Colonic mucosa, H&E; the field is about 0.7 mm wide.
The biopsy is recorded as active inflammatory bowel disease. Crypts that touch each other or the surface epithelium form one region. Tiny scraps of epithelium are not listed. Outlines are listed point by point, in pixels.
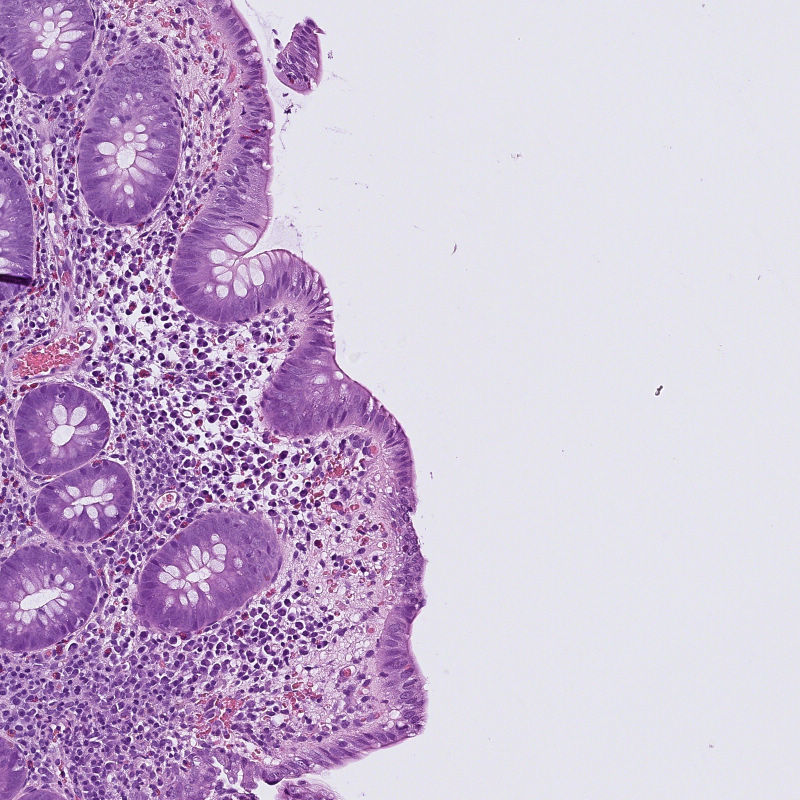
Epithelium:
0,0 0,54 25,87 46,97 68,89 86,63 96,35 88,2
154,43 129,51 106,77 79,147 84,199 113,226 131,226 149,215 181,160 172,69
200,0 239,72 241,121 222,164 218,188 181,239 171,284 186,308 217,324 240,324 276,305 297,307 305,317 298,348 263,392 266,421 294,438 361,428 378,444 386,465 381,507 392,519 396,536 390,583 394,603 376,659 380,686 391,711 383,722 342,733 330,743 277,765 252,761 221,748 204,748 189,770 167,786 162,799 258,799 253,793 258,780 276,785 277,799 340,799 330,786 311,782 306,775 344,767 405,740 421,729 427,712 425,681 411,645 413,622 424,603 425,564 410,518 418,501 415,464 401,424 336,360 331,300 321,275 304,272 303,260 283,249 266,253 268,263 259,264 263,278 259,284 240,274 241,268 249,266 247,254 258,244 272,217 269,184 275,115 263,56 246,20 232,0
313,20 296,27 276,63 278,79 300,93 309,91 322,72 319,35 323,31
0,154 0,303 32,284 34,216 25,183
49,383 23,400 14,425 16,446 25,464 36,473 66,474 40,493 36,512 53,536 82,544 105,536 126,518 134,498 133,484 127,471 115,462 87,464 110,435 111,421 103,404 81,387
84,558 27,546 0,567 0,648 45,648 86,622 101,585; excluding 60,591 57,597 42,606 34,609 23,609 21,607 21,602 26,597 38,593 42,590
272,527 259,516 224,512 181,532 142,574 132,600 139,620 162,631 193,632 241,607 277,578 283,564
0,737 0,799 12,799 26,780 26,765 19,751
Epithelium makes up about 40% of the tissue, in 9 regions, 5 cut by the border.